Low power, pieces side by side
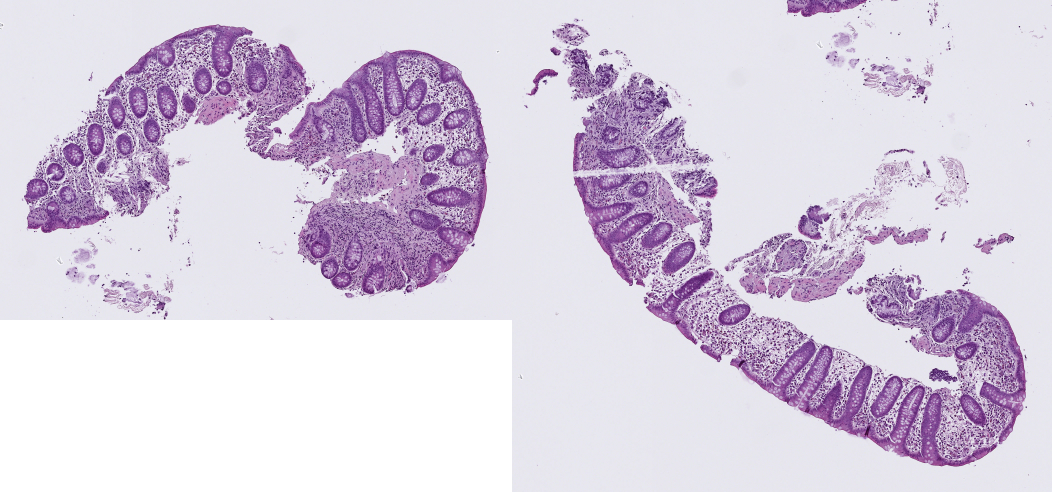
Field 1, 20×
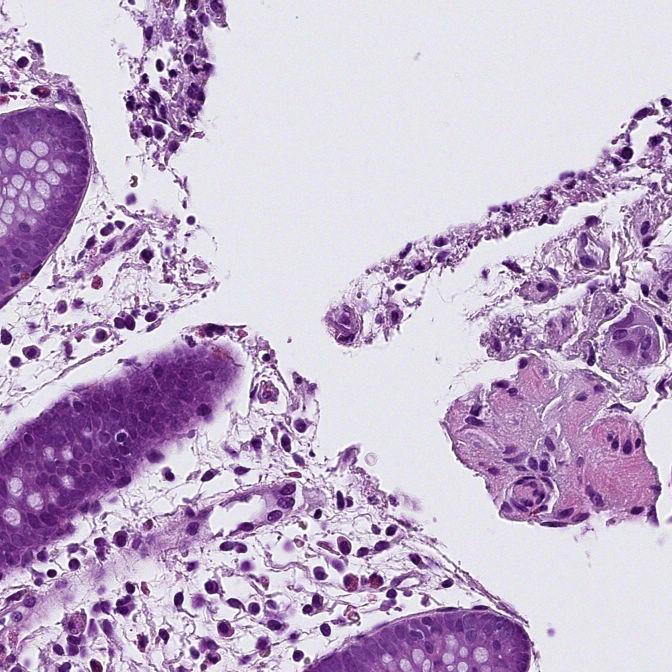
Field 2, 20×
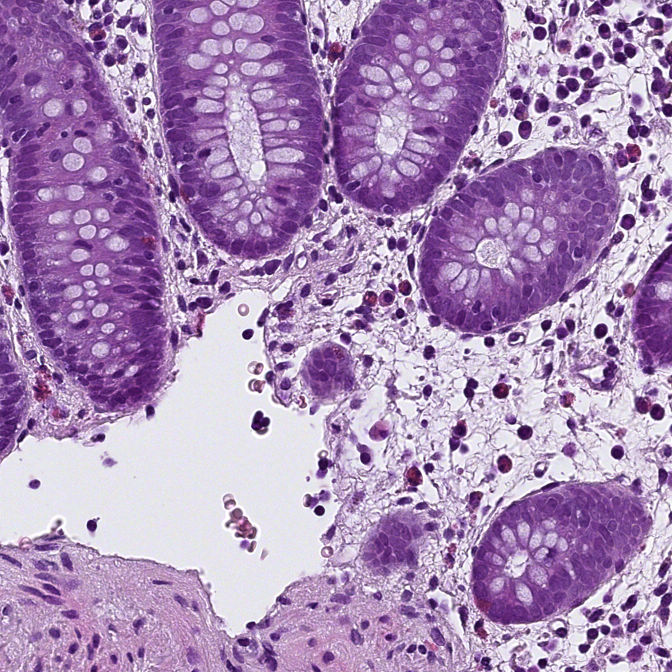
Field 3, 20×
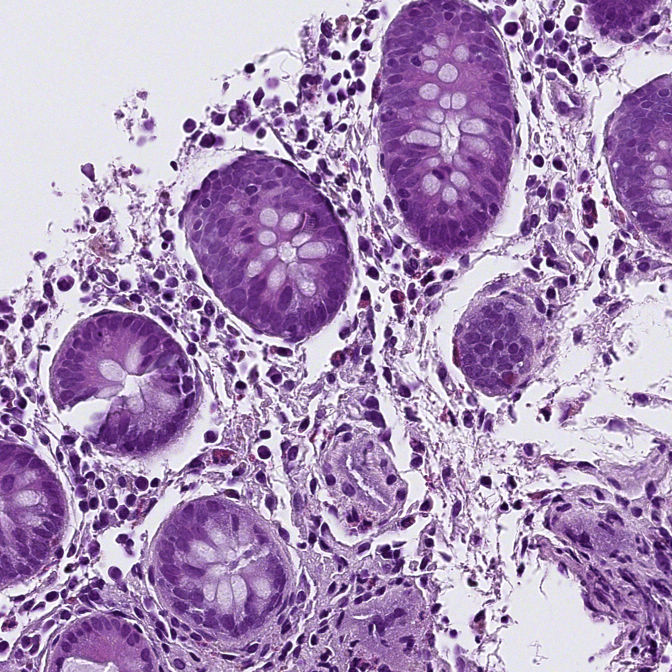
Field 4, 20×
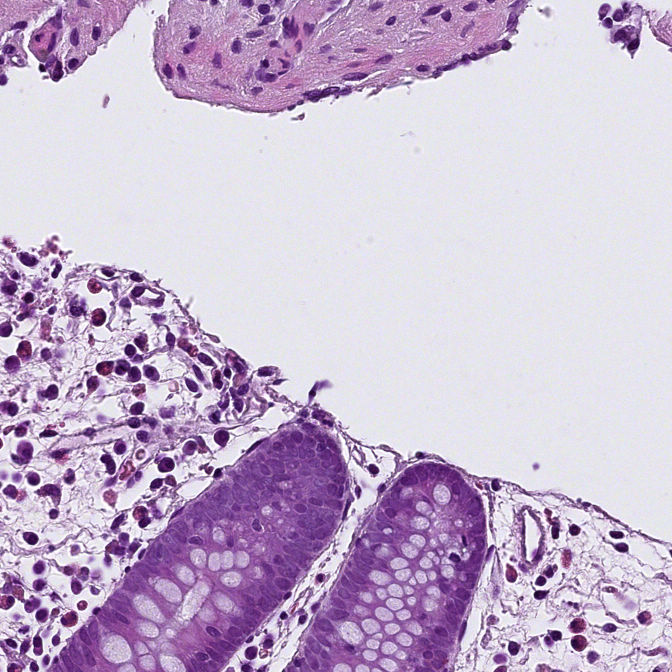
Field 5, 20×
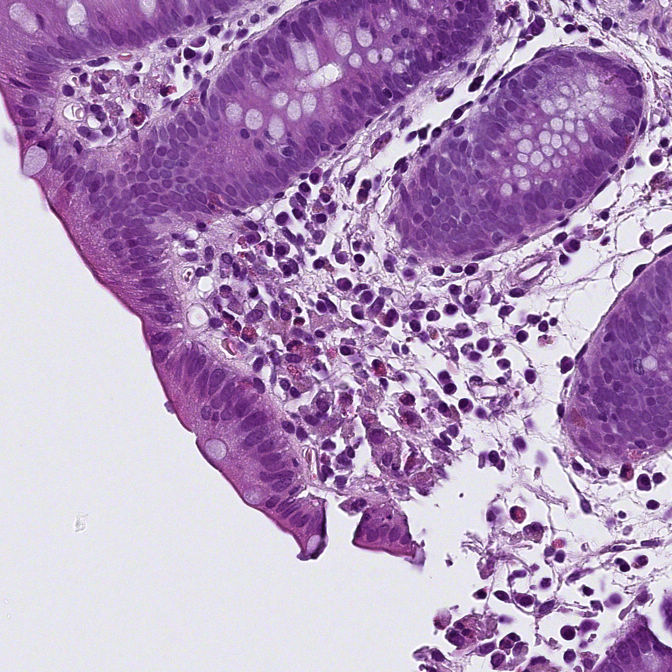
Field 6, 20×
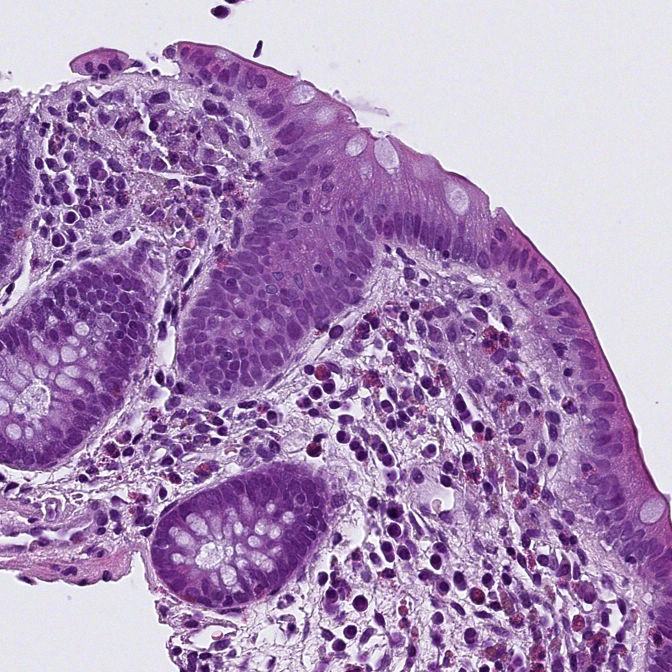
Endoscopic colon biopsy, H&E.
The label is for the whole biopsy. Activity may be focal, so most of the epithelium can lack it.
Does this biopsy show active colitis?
Inactive: the epithelium is free of neutrophils.